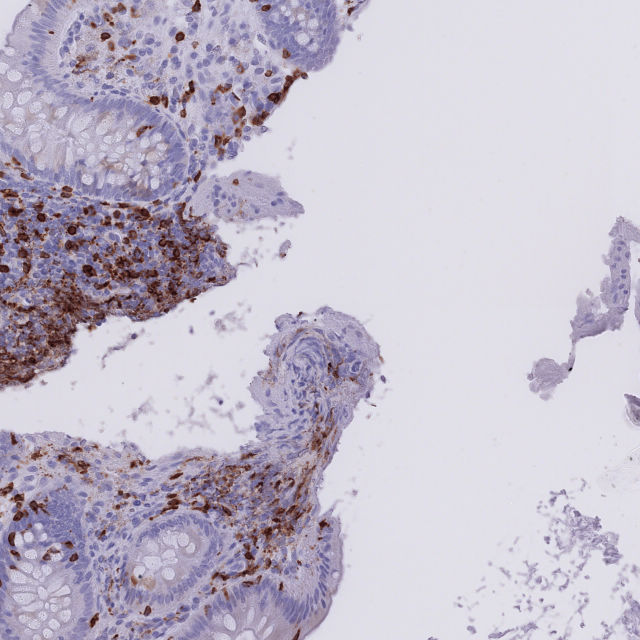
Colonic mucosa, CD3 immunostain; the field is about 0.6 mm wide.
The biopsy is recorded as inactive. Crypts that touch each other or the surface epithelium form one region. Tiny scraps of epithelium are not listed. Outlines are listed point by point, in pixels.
Epithelium makes up about 30% of the tissue, in 5 regions, 4 cut by the border.
Epithelium:
(30, 0) (0, 46) (0, 157) (106, 202) (167, 197) (188, 166) (173, 120) (142, 100) (79, 92) (58, 63) (72, 15) (97, 0)
(249, 0) (269, 47) (285, 64) (316, 73) (332, 61) (342, 42) (338, 0)
(76, 483) (40, 492) (2, 534) (0, 639) (91, 638) (97, 583) (85, 495)
(225, 532) (193, 511) (149, 524) (115, 559) (115, 600) (127, 613) (145, 616) (176, 607) (217, 567) (227, 547)
(341, 520) (328, 510) (317, 521) (294, 581) (258, 576) (224, 588) (168, 639) (311, 636) (330, 615) (345, 578)